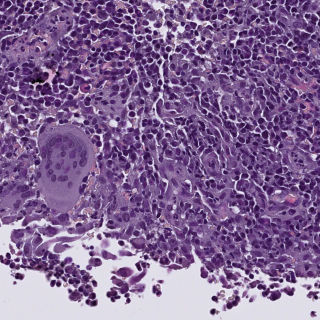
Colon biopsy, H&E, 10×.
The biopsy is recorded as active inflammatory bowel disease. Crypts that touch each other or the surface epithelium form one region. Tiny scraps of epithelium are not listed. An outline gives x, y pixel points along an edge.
There is no epithelium in this field.